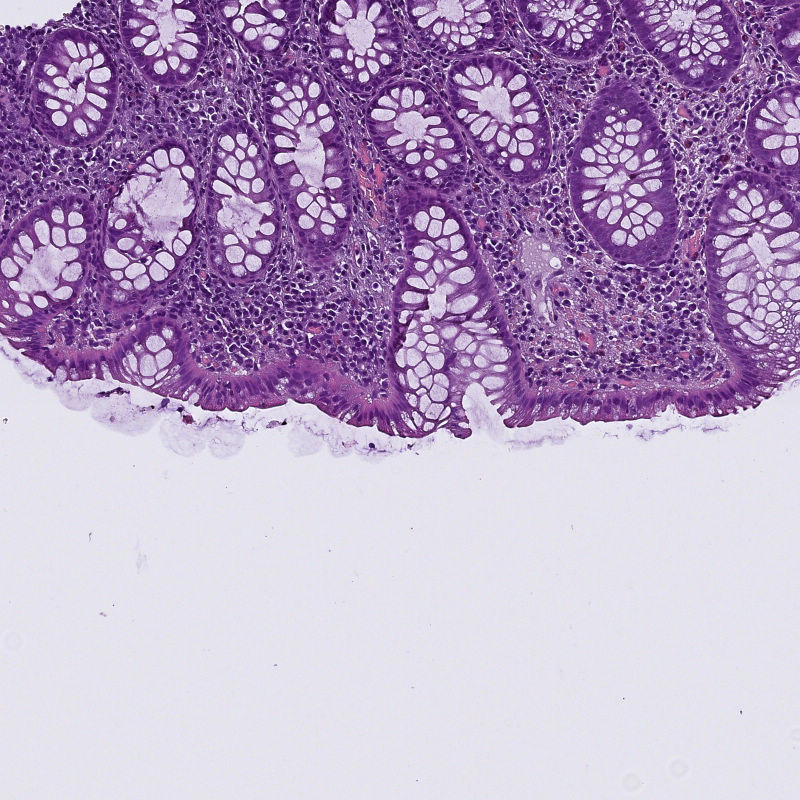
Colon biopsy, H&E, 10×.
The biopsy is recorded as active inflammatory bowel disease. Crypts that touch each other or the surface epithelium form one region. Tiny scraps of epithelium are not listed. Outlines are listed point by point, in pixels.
Epithelium makes up about 55% of the tissue, in 11 regions, 7 cut by the border.
Epithelium:
0,249 0,333 13,348 66,382 113,379 212,412 265,410 291,400 390,436 417,439 447,429 463,438 464,397 472,385 514,428 558,418 584,425 647,420 668,409 692,420 747,408 799,369 799,207 774,180 744,171 722,185 703,238 710,321 733,369 725,381 604,394 536,390 526,382 473,237 445,199 461,187 467,170 458,125 484,162 510,182 535,182 550,163 550,122 531,77 500,56 472,55 503,35 497,0 405,0 419,41 460,60 448,73 452,116 419,81 381,86 395,74 405,46 384,0 330,0 322,11 319,43 337,80 357,93 381,87 366,110 366,125 379,154 404,181 398,218 406,266 392,300 391,391 385,398 369,400 307,359 282,360 248,375 213,375 194,362 184,331 168,318 141,325 110,349 56,345 50,324 79,297 88,273 96,213 82,196 65,194 42,205; excluding 75,255 64,263 53,278 51,287 45,288 40,285 30,290 17,289 13,286 23,282 27,271 33,264 34,257 44,249 54,247 61,251 73,250
68,28 53,34 41,51 32,83 33,109 52,141 79,147 96,141 108,129 118,98 119,72 101,39
123,0 122,40 140,71 164,86 192,79 209,46 199,2
304,68 276,71 264,86 266,142 243,119 225,123 213,138 204,206 208,260 241,286 259,279 281,246 280,198 304,260 319,272 335,262 354,216 354,174 339,112 322,77; excluding 301,129 316,132 323,152 321,184 315,191 293,157 301,143
211,0 229,33 262,60 276,58 289,46 302,0
515,0 527,29 559,58 582,61 596,54 611,35 613,15 606,0
615,84 601,91 574,146 571,202 612,258 645,266 664,258 677,236 676,168 656,116 633,89
622,0 642,44 681,84 710,90 738,68 741,33 723,0
767,94 751,111 746,141 767,168 782,179 799,181 799,84
799,9 782,17 777,23 777,27 774,33 774,42 779,52 794,72 798,75
177,140 142,156 102,215 94,271 108,311 160,298 197,246 201,176; excluding 177,171 187,186 194,208 176,227 176,233 167,246 148,232 141,202 163,173